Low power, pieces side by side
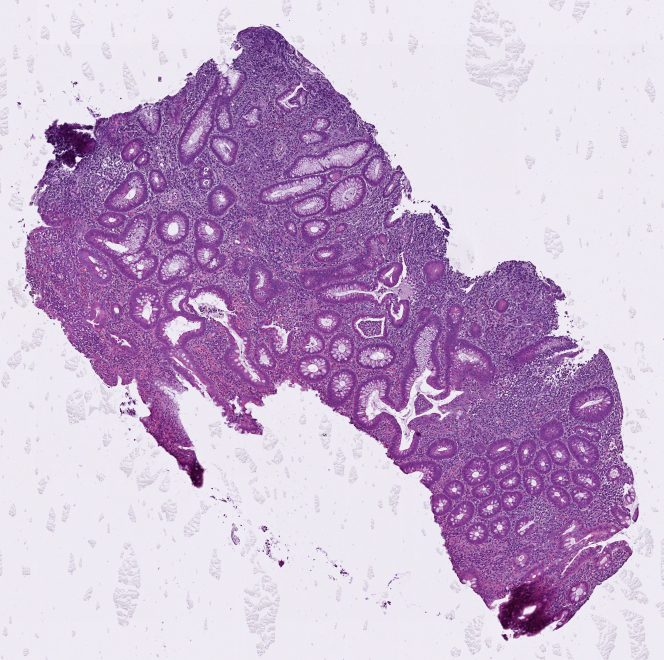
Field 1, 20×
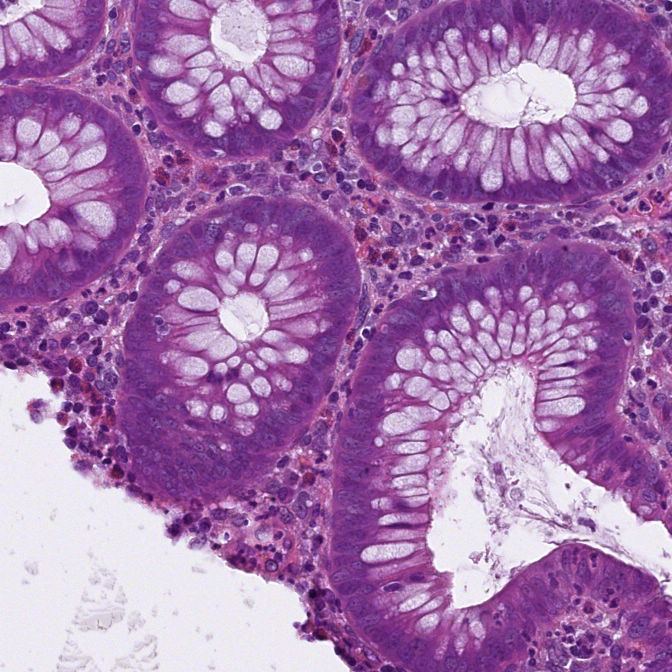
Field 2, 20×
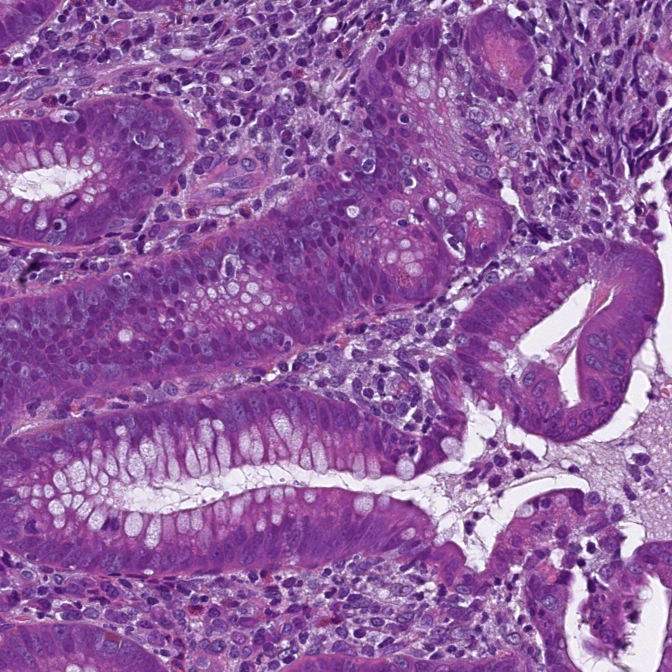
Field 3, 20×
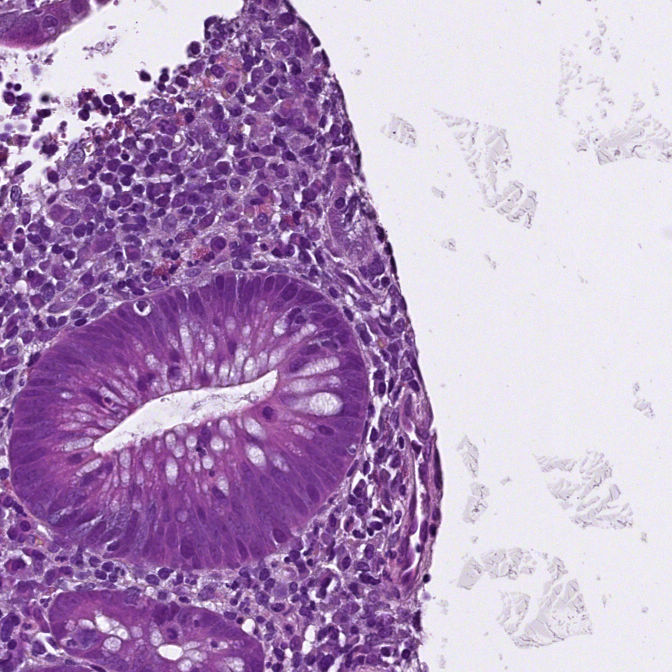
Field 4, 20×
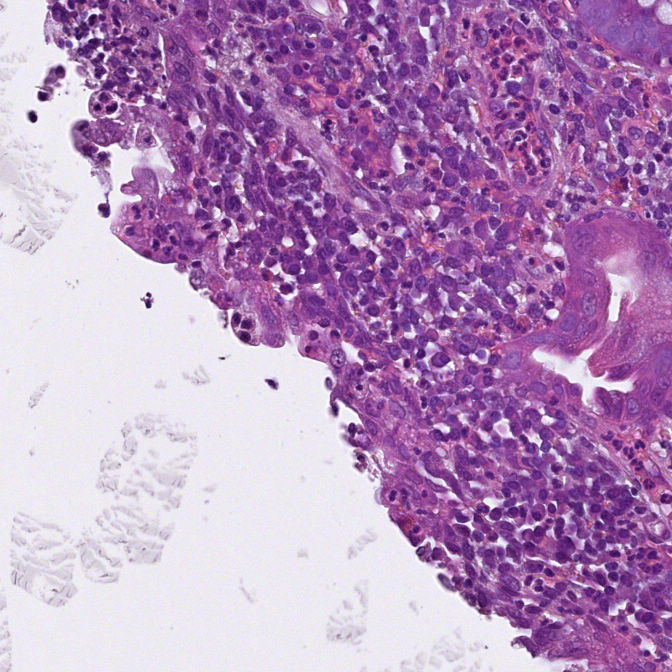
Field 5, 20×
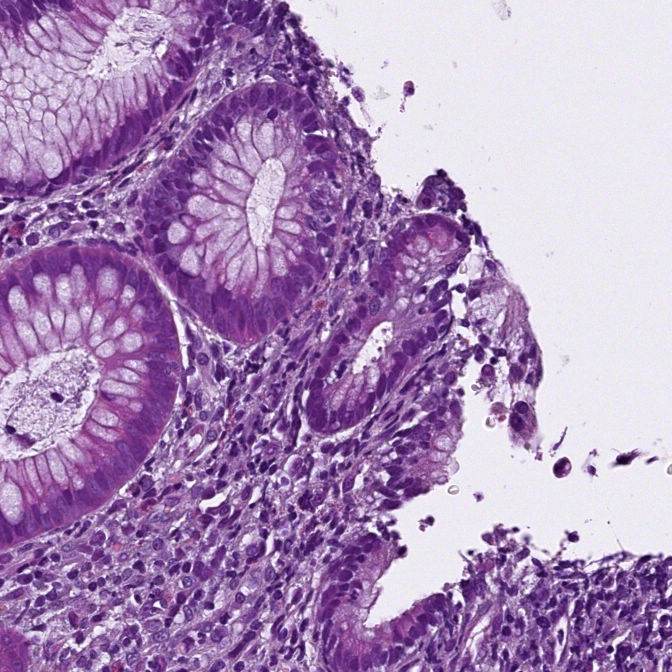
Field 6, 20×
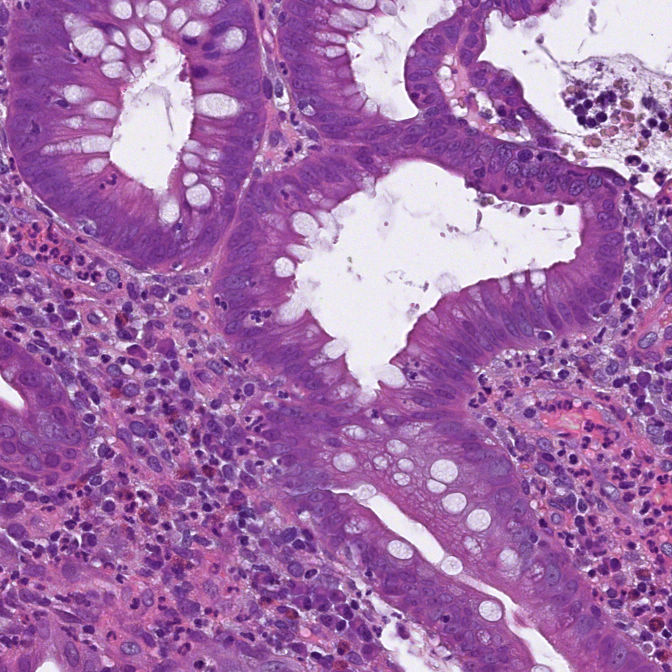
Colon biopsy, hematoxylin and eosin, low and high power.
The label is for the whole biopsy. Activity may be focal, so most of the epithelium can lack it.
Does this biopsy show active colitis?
Inflammatory bowel disease, active.